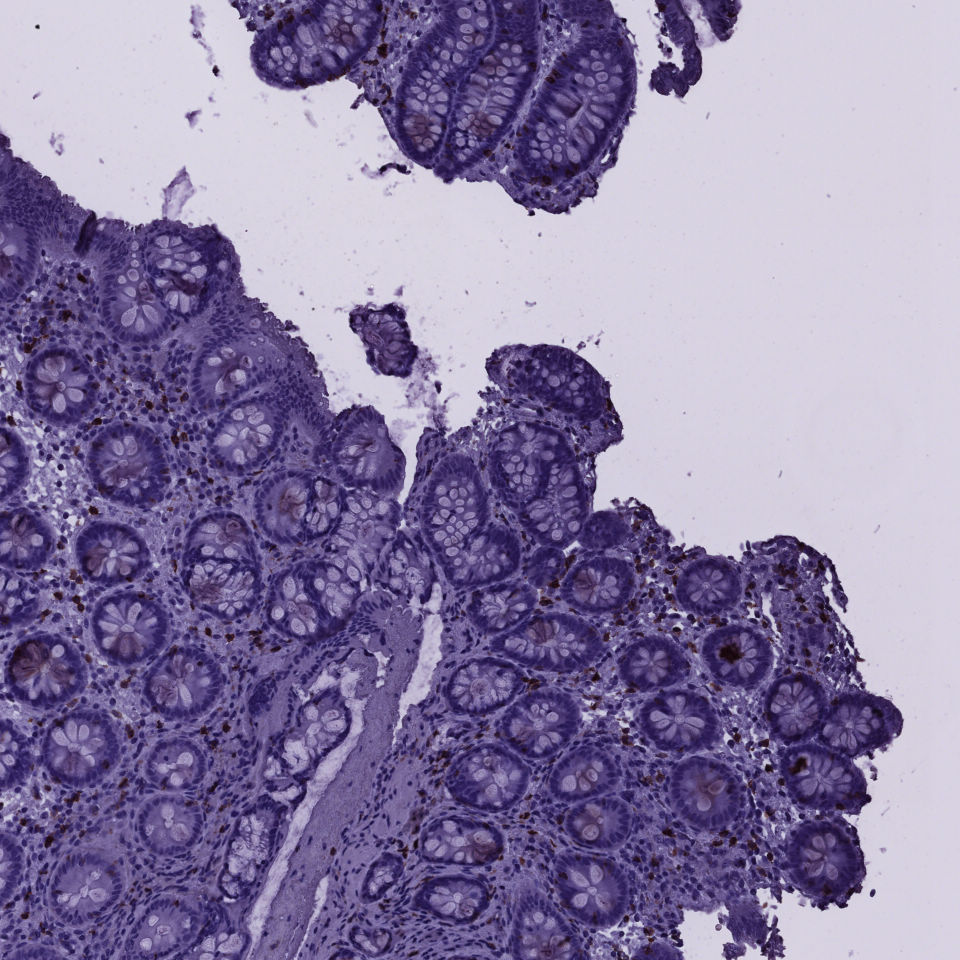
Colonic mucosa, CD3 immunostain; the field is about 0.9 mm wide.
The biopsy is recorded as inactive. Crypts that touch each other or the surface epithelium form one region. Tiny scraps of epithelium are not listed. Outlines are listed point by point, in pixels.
Epithelium makes up about 55% of the tissue, in 44 regions, 16 cut by the border.
Epithelium:
(382, 1) (313, 0) (291, 10) (255, 40) (255, 70) (281, 89) (299, 89) (350, 72) (376, 45) (384, 21)
(536, 0) (437, 0) (441, 20) (409, 55) (394, 125) (407, 156) (437, 156) (433, 173) (448, 178) (496, 148) (535, 80)
(609, 0) (559, 0) (578, 35) (538, 92) (516, 145) (521, 171) (534, 183) (551, 184) (590, 165) (633, 98) (635, 57) (611, 28)
(656, 0) (670, 39) (682, 49) (683, 67) (680, 69) (671, 62) (662, 62) (650, 74) (649, 83) (662, 94) (674, 91) (683, 96) (702, 74) (701, 52) (694, 38) (695, 27) (684, 0)
(696, 0) (715, 35) (721, 40) (728, 39) (739, 11) (735, 0)
(0, 135) (0, 304) (24, 293) (44, 248) (95, 261) (100, 320) (113, 338) (141, 346) (175, 334) (194, 340) (192, 398) (204, 412) (221, 412) (206, 438) (216, 470) (258, 468) (292, 424) (312, 441) (315, 469) (277, 472) (252, 502) (256, 524) (275, 542) (327, 540) (319, 558) (279, 571) (265, 598) (267, 623) (297, 643) (248, 693) (249, 726) (271, 732) (259, 772) (268, 788) (304, 783) (345, 743) (354, 717) (340, 685) (305, 695) (348, 647) (353, 659) (413, 651) (424, 622) (411, 606) (432, 599) (437, 565) (450, 585) (473, 591) (468, 617) (496, 652) (546, 671) (580, 670) (601, 655) (589, 624) (532, 613) (538, 589) (563, 574) (569, 544) (598, 552) (630, 535) (617, 514) (589, 512) (588, 488) (560, 431) (522, 419) (491, 444) (491, 481) (540, 545) (522, 567) (524, 580) (506, 581) (520, 568) (519, 540) (490, 516) (479, 465) (466, 454) (439, 464) (420, 527) (400, 530) (406, 458) (385, 418) (357, 403) (330, 408) (315, 356) (289, 335) (297, 326) (245, 294) (225, 238) (170, 220) (131, 230) (99, 217) (15, 157)
(51, 347) (37, 355) (25, 368) (26, 400) (47, 423) (73, 425) (95, 404) (97, 379) (77, 352) (67, 347)
(358, 306) (350, 314) (348, 326) (360, 335) (368, 364) (379, 374) (408, 378) (420, 351) (411, 339) (403, 308) (394, 303) (379, 309)
(486, 359) (491, 381) (533, 395) (564, 413) (595, 417) (603, 408) (599, 374) (571, 351) (519, 343) (495, 349)
(25, 508) (0, 512) (0, 631) (33, 622) (44, 604) (38, 587) (15, 572) (46, 564) (55, 537) (46, 520)
(0, 426) (0, 502) (25, 485) (30, 474) (30, 456) (21, 438) (15, 432)
(107, 427) (87, 452) (86, 466) (94, 486) (105, 498) (122, 506) (155, 505) (170, 482) (160, 439) (141, 425)
(214, 511) (197, 519) (185, 536) (182, 584) (197, 607) (233, 622) (248, 616) (261, 597) (262, 563) (246, 521) (230, 511)
(38, 633) (23, 640) (10, 655) (5, 680) (18, 701) (34, 709) (48, 709) (67, 703) (83, 691) (87, 669) (69, 642) (56, 634)
(78, 534) (74, 546) (76, 563) (95, 584) (118, 585) (132, 581) (149, 564) (145, 538) (127, 525) (97, 520)
(117, 592) (96, 605) (91, 619) (93, 641) (109, 661) (123, 666) (136, 665) (155, 657) (163, 648) (169, 629) (168, 617) (162, 607) (148, 596) (137, 592)
(632, 568) (615, 557) (582, 561) (569, 573) (562, 584) (561, 594) (568, 604) (581, 612) (613, 614) (620, 611) (633, 594) (635, 575)
(660, 636) (650, 635) (635, 642) (620, 659) (619, 672) (626, 685) (647, 691) (688, 676) (686, 658) (674, 644)
(706, 556) (681, 573) (676, 582) (676, 597) (682, 608) (699, 615) (723, 613) (737, 603) (741, 593) (740, 578) (728, 561)
(708, 636) (702, 656) (718, 681) (734, 687) (754, 687) (768, 675) (773, 661) (772, 648) (754, 629) (731, 625)
(819, 623) (800, 625) (795, 631) (800, 643) (808, 649) (821, 647) (827, 640) (826, 628)
(0, 719) (0, 790) (7, 790) (24, 782) (32, 773) (33, 755) (25, 736) (13, 724)
(99, 711) (72, 711) (46, 729) (40, 761) (56, 781) (77, 788) (91, 787) (117, 764) (120, 740) (116, 727)
(182, 737) (158, 742) (148, 754) (144, 766) (147, 778) (166, 793) (144, 802) (137, 816) (136, 829) (145, 847) (161, 857) (174, 857) (189, 850) (203, 829) (203, 812) (198, 801) (180, 793) (195, 788) (203, 780) (206, 758) (197, 744)
(197, 647) (186, 645) (172, 649) (144, 677) (145, 698) (155, 712) (167, 719) (198, 718) (221, 696) (223, 674) (215, 660)
(474, 656) (451, 672) (443, 695) (455, 714) (481, 718) (510, 703) (520, 692) (524, 677) (506, 661)
(468, 749) (453, 763) (446, 776) (447, 789) (455, 803) (488, 813) (516, 806) (529, 786) (528, 767) (495, 743)
(569, 695) (542, 690) (518, 701) (502, 719) (506, 742) (531, 759) (555, 755) (569, 744) (580, 723) (580, 710)
(583, 747) (559, 763) (549, 787) (558, 802) (572, 807) (566, 819) (572, 839) (585, 848) (612, 850) (624, 842) (631, 828) (631, 811) (626, 803) (609, 796) (618, 788) (620, 771) (604, 751)
(640, 711) (642, 731) (656, 747) (667, 752) (703, 749) (715, 742) (719, 733) (714, 708) (708, 699) (685, 689) (662, 692)
(690, 758) (673, 772) (672, 802) (692, 826) (703, 831) (718, 830) (737, 816) (743, 805) (742, 787) (724, 764) (707, 757)
(777, 679) (765, 696) (764, 718) (775, 737) (792, 745) (781, 759) (790, 795) (810, 809) (863, 802) (865, 777) (856, 761) (894, 733) (896, 710) (876, 696) (842, 692) (828, 697) (818, 681) (803, 673)
(0, 830) (0, 909) (14, 894) (24, 870) (21, 848) (12, 837)
(103, 848) (90, 846) (70, 853) (53, 876) (49, 904) (68, 927) (93, 924) (123, 893) (123, 869) (117, 858)
(289, 806) (262, 797) (245, 808) (227, 837) (213, 889) (155, 899) (116, 959) (246, 959) (256, 906) (291, 829)
(399, 855) (385, 853) (369, 866) (360, 885) (360, 898) (363, 902) (375, 903) (383, 899) (403, 880) (405, 863)
(447, 814) (423, 830) (418, 850) (429, 863) (464, 871) (428, 879) (415, 895) (413, 906) (439, 920) (466, 927) (479, 920) (488, 908) (490, 897) (477, 875) (463, 872) (497, 861) (504, 852) (504, 838) (486, 821)
(523, 883) (515, 902) (510, 936) (513, 959) (586, 959) (574, 928) (544, 894)
(562, 856) (555, 866) (556, 892) (562, 904) (585, 925) (599, 928) (614, 926) (626, 912) (630, 900) (629, 885) (617, 864) (601, 857) (578, 854)
(806, 823) (793, 834) (787, 851) (791, 876) (812, 894) (840, 892) (856, 876) (858, 852) (837, 825)
(7, 959) (65, 959) (55, 950) (41, 945) (29, 945)
(397, 935) (386, 927) (358, 922) (348, 931) (349, 945) (338, 948) (325, 959) (375, 959) (393, 948)
(632, 958) (632, 959) (681, 959) (672, 950) (661, 943) (643, 945) (636, 951) (635, 955)
(726, 902) (729, 916) (725, 918) (734, 942) (723, 945) (722, 956) (737, 959) (745, 954) (747, 944) (754, 949) (758, 946) (760, 955) (767, 959) (781, 958) (786, 947) (778, 927) (779, 919) (774, 916) (769, 924) (768, 914) (762, 912) (758, 904)